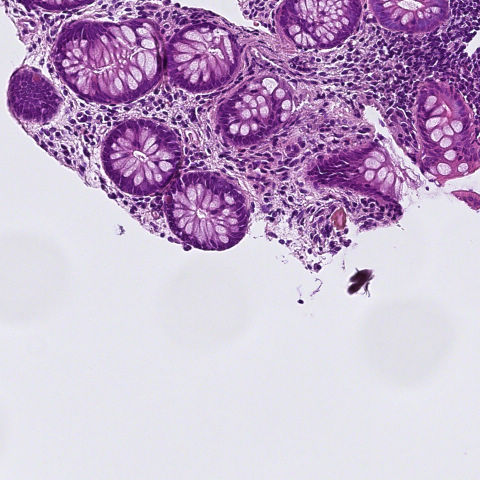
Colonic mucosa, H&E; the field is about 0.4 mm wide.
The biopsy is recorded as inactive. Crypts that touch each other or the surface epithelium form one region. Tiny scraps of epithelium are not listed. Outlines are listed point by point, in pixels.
Epithelium:
14,74 8,89 11,111 23,120 38,124 53,119 60,107 60,97 53,84 35,71 20,70
18,1 26,7 33,10 44,10 52,13 58,13 59,12 65,12 73,9 77,9 89,5 96,0 18,0
52,52 58,75 77,96 118,105 143,96 164,77 195,94 219,89 237,74 244,49 219,22 194,20 166,40 157,22 139,16 72,23
106,137 101,160 112,182 137,197 166,191 166,219 182,243 219,252 246,235 251,214 241,188 207,171 183,174 182,146 168,127 145,118 131,119
282,78 251,77 218,108 215,125 225,141 245,148 298,123 301,103
277,25 281,37 295,49 329,50 356,31 363,8 360,0 285,0 278,9
370,0 370,8 379,22 387,29 403,34 420,34 436,29 449,15 447,0
432,82 417,99 422,156 418,163 423,174 441,184 479,169 479,139 473,133 461,95 450,86
409,172 384,146 373,141 321,156 307,169 305,179 315,189 354,191 394,206 403,196
Epithelium makes up about 45% of the tissue, in 9 regions, 4 cut by the border.